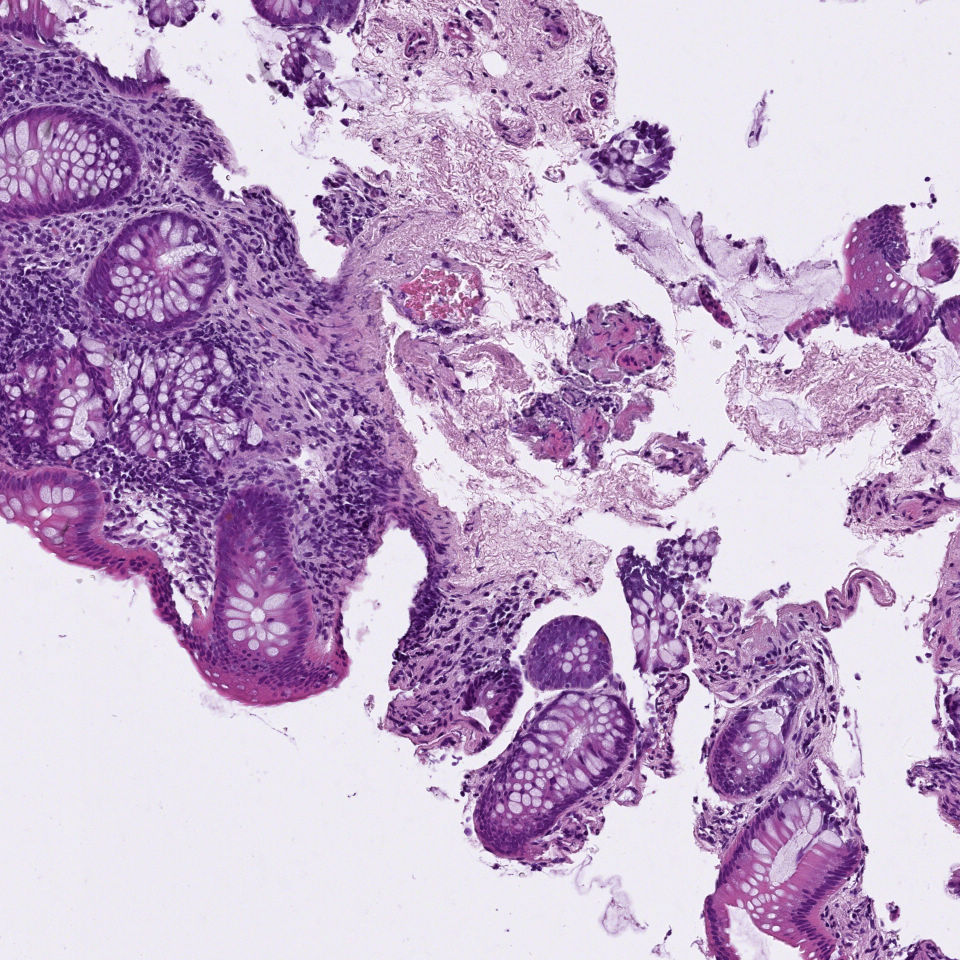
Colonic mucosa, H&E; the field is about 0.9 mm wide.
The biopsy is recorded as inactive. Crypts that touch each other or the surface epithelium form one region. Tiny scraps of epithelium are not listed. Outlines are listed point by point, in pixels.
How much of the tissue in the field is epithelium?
About 30%.
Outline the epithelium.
0,125 0,221 103,209 139,176 134,140 83,109 39,106
0,0 0,37 15,37 28,45 43,48 65,36 66,24 42,0
170,84 170,79 158,66 157,59 151,55 150,48 144,52 143,62 138,65 135,78 125,74 121,79 113,76 108,68 99,62 93,66 100,78 115,91 132,98 154,96 166,90
138,14 145,15 152,28 158,27 161,32 168,24 177,27 186,25 195,17 204,0 145,0 143,5 138,5
204,120 185,141 181,174 197,194 220,204 226,201 225,192 213,170 225,161 229,149 213,125
251,0 258,14 268,21 275,31 284,35 288,53 281,61 281,72 285,79 300,85 306,78 305,69 310,64 312,55 320,51 317,43 330,44 331,39 327,32 335,31 352,22 361,0
658,122 638,119 589,156 590,165 603,184 632,195 658,184 668,175 676,148 669,129
206,223 162,210 128,224 87,276 94,318 76,344 22,348 0,363 15,450 73,463 115,446 141,463 212,470 274,452 230,344 142,338 196,321 225,288 224,253
958,249 950,240 936,238 929,258 917,266 925,284 913,284 903,276 910,257 903,212 896,205 885,205 852,227 843,246 845,282 834,300 803,312 783,332 802,349 813,329 833,321 863,337 876,335 904,353 937,326 959,350 959,295 939,305 930,290 952,280 959,265
0,463 0,515 26,527 68,564 144,584 201,677 219,694 254,707 321,694 345,678 351,661 341,632 344,619 339,612 334,616 333,643 324,649 316,638 310,592 295,565 294,509 286,496 264,486 233,494 217,522 214,599 186,623 161,559 102,535 103,502 87,476 57,469 20,473
587,617 553,619 526,651 531,683 561,693 518,730 476,804 477,836 499,857 527,857 533,842 570,807 613,777 638,726 623,698 592,689 609,675 613,658 605,632
717,529 696,536 687,529 676,538 662,539 656,545 654,564 631,546 620,555 618,578 630,611 631,627 642,633 634,641 640,670 656,675 675,674 688,664 690,652 679,617 685,600 679,578 709,578 721,542
515,667 488,670 465,692 455,725 464,740 466,755 476,755 489,747 513,716 523,691 522,678
808,671 781,678 760,695 757,703 739,710 729,720 708,765 709,777 721,797 729,801 752,797 780,775 800,707 813,690 814,679
813,782 780,791 728,851 704,903 713,959 740,959 730,938 730,907 803,959 848,959 824,927 822,910 857,869 862,851